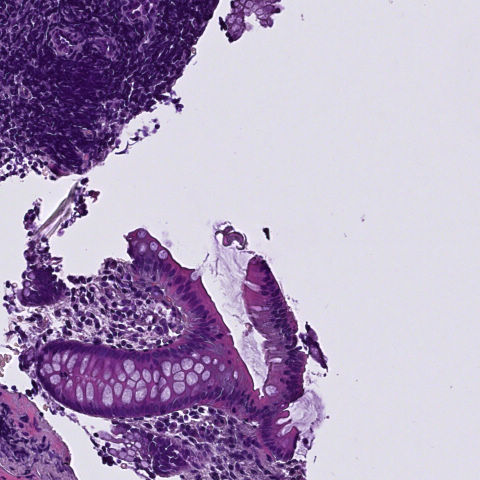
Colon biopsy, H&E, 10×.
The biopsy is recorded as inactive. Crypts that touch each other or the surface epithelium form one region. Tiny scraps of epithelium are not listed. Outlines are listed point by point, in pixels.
Epithelium makes up about 30% of the tissue, in 2 regions.
Epithelium:
(32, 357) (34, 374) (51, 397) (110, 422) (109, 431) (92, 436) (98, 455) (114, 465) (129, 463) (138, 476) (168, 477) (196, 469) (201, 455) (181, 441) (145, 431) (136, 417) (216, 406) (253, 422) (264, 449) (284, 461) (301, 440) (291, 407) (305, 394) (308, 359) (293, 312) (259, 255) (248, 261) (242, 284) (247, 314) (263, 338) (267, 373) (259, 387) (200, 275) (144, 229) (127, 238) (130, 268) (136, 277) (157, 283) (181, 309) (185, 329) (180, 338) (146, 351) (55, 340)
(26, 275) (18, 292) (18, 298) (23, 305) (49, 307) (63, 298) (66, 286) (49, 269) (34, 268)